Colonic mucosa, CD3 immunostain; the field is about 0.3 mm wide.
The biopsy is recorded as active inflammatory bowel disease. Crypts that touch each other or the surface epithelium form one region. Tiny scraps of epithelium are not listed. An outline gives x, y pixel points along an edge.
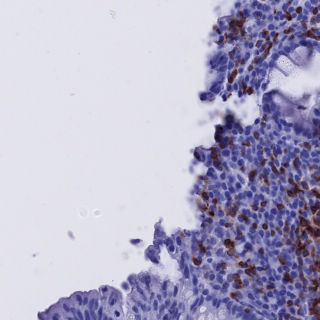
Epithelium:
222,50 211,53 206,60 206,74 203,80 203,88 197,95 198,99 202,102 212,99 224,83 229,57
289,42 274,52 262,67 257,95 275,123 300,137 319,140 319,89 313,93 305,92 300,97 293,97 278,88 268,89 280,57 286,57 295,67 308,70 319,53 319,43 310,39
264,319 226,297 220,297 205,290 187,261 184,234 178,230 170,237 167,236 160,220 153,226 153,244 145,250 145,255 154,263 158,263 159,246 164,244 171,259 177,264 179,275 174,281 167,275 162,277 151,272 130,274 121,283 126,296 111,286 102,285 97,290 80,291 62,298 40,317 40,319
Epithelium makes up about 25% of the tissue, in 3 regions, 2 cut by the border.